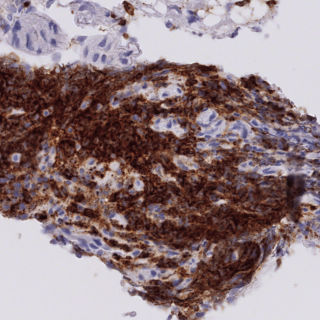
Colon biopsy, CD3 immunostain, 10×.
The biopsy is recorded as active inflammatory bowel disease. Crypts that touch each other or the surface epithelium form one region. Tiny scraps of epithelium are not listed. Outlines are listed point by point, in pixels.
There is no epithelium in this field.